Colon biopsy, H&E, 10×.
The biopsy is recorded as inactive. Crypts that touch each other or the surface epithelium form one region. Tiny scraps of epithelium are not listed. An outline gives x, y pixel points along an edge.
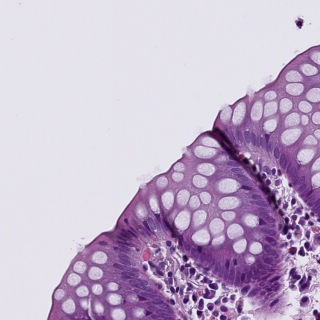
Epithelium:
(319, 45) (235, 100) (138, 192) (115, 227) (70, 263) (48, 319) (179, 319) (146, 267) (162, 240) (235, 287) (257, 314) (282, 313) (278, 221) (249, 156) (275, 164) (319, 219)
Epithelium makes up about 75% of the tissue, in 1 region, 1 cut by the border.